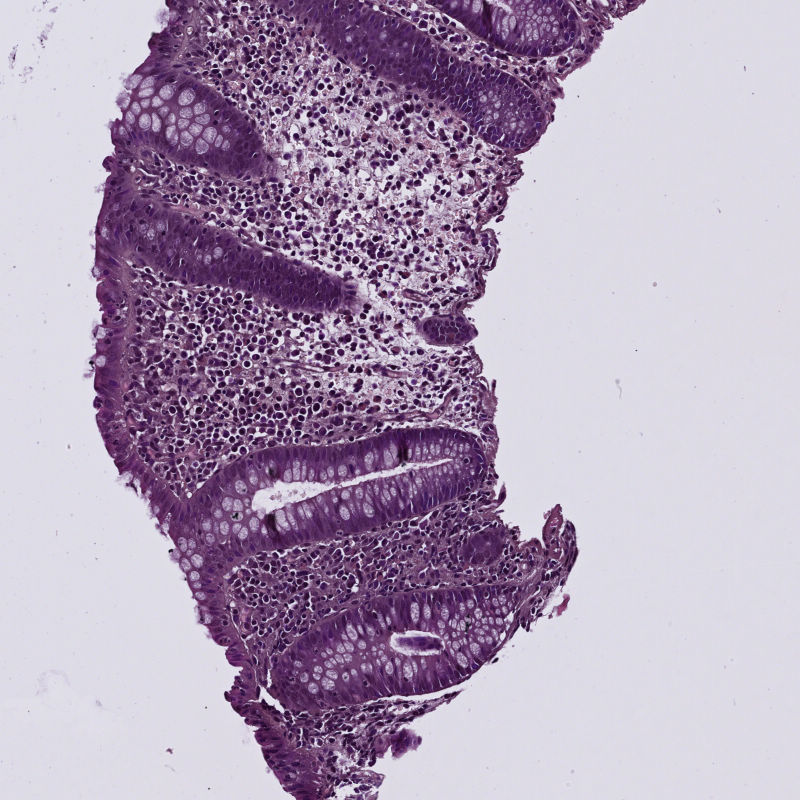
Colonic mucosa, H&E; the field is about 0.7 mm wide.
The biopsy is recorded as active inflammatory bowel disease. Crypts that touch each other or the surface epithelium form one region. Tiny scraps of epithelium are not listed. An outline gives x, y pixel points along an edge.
Epithelium:
166,0 165,26 149,41 148,57 127,79 127,95 118,101 121,116 111,125 114,152 104,161 108,178 94,246 101,313 92,360 96,422 119,474 148,502 172,539 175,564 196,602 198,621 237,669 223,697 254,729 267,764 296,799 326,799 315,761 290,743 260,706 253,665 226,607 223,577 261,552 359,534 464,499 481,486 489,464 472,434 440,426 400,428 354,443 257,451 191,495 177,497 138,457 122,414 129,263 189,286 222,286 292,311 349,317 362,301 357,285 245,246 229,232 137,191 133,167 143,149 231,178 261,176 273,162 245,115 216,91 174,70 172,58 195,13 195,0; excluding 254,507 256,495 260,491 271,489 278,483 287,485 314,484 326,486 326,489 317,495 288,503 285,506 276,508 270,512 259,510
266,0 307,26 332,53 413,87 488,144 520,154 547,128 543,102 517,78 459,59 399,17 356,0
428,0 473,35 521,58 556,56 581,34 567,0
415,327 428,340 441,344 460,345 475,336 475,328 470,324 440,317 420,321
527,586 418,589 366,601 300,638 274,666 270,691 286,707 315,712 462,683 464,671 479,670 501,649
504,533 500,529 488,529 476,534 463,546 462,561 470,567 484,567 494,563 503,553 506,544
Epithelium makes up about 40% of the tissue, in 6 regions, 3 cut by the border.